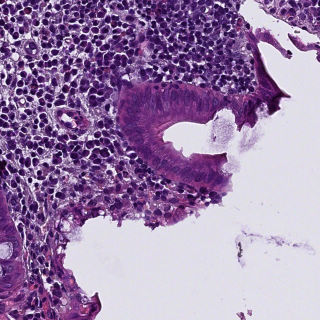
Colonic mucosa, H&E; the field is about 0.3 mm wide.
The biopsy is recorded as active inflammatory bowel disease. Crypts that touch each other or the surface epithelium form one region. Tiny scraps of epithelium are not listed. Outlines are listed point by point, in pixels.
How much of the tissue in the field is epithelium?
About 20%.
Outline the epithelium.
(291, 51) (284, 49) (266, 29) (251, 32) (246, 48) (256, 62) (258, 85) (245, 97) (228, 97) (180, 84) (139, 84) (120, 102) (122, 130) (135, 150) (161, 174) (192, 186) (222, 189) (231, 177) (226, 156) (185, 155) (164, 138) (165, 132) (178, 123) (206, 124) (222, 111) (228, 111) (241, 127) (254, 126) (261, 118) (274, 114) (284, 92) (269, 73) (259, 43) (271, 45) (287, 59) (292, 58)
(0, 185) (0, 294) (5, 294) (17, 289) (23, 280) (25, 269) (23, 245) (11, 219)
(59, 251) (54, 258) (55, 267) (69, 294) (68, 311) (59, 319) (94, 319) (101, 307) (97, 292) (90, 298) (77, 284) (73, 272) (63, 266) (66, 255)